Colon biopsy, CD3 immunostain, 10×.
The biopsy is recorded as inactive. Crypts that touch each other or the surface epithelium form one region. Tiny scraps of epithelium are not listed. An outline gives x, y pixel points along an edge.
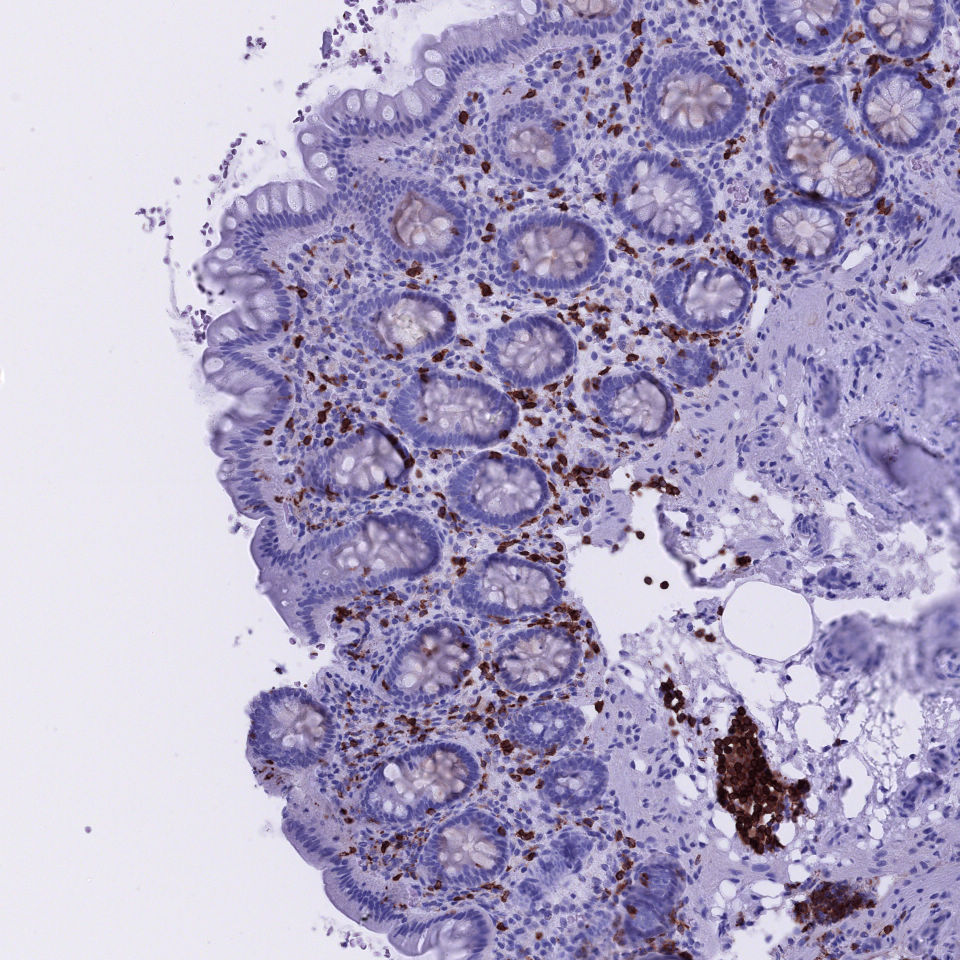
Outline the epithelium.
636,0 490,0 495,14 427,36 415,50 415,80 397,93 353,87 321,103 295,138 305,177 241,195 221,217 219,241 202,272 239,303 207,330 199,368 234,402 210,425 209,443 221,460 217,478 237,512 258,521 250,553 264,592 305,646 326,638 335,606 428,574 441,545 427,519 402,510 369,514 304,541 289,532 275,493 271,439 291,411 292,387 257,355 287,330 295,308 277,254 344,222 396,263 428,265 455,255 467,234 462,209 429,177 386,164 383,152 429,130 481,77 514,68 548,46 616,34
523,99 496,114 490,130 492,150 512,174 544,181 569,163 569,142 562,124 544,103
658,57 645,106 659,133 680,146 698,146 726,137 743,121 748,95 738,78 688,52
760,0 769,29 778,39 805,53 815,52 836,40 852,15 852,0
822,77 782,97 767,132 769,156 796,195 768,210 765,233 778,254 804,263 835,255 844,233 838,211 869,199 885,176 883,159 855,138 841,95
894,66 881,71 866,84 859,113 875,140 907,153 923,145 936,131 943,108 940,94 931,82 915,70
861,0 861,20 873,41 891,55 913,57 922,54 942,30 942,0
498,240 497,256 505,276 533,289 581,287 599,272 606,257 605,242 595,228 560,213 534,213 510,226
617,164 607,178 609,203 640,237 689,246 710,232 714,203 697,173 657,151
453,310 427,293 385,291 362,299 349,314 348,328 375,354 398,359 446,344 456,327
387,412 412,439 435,448 499,443 519,418 516,405 487,382 441,370 414,377 394,394
543,314 516,319 487,334 487,359 511,384 522,388 543,386 563,375 573,362 575,345 569,333
591,384 589,400 611,428 640,440 662,437 670,427 674,416 673,398 665,384 651,373 620,372 598,378
665,276 656,290 659,301 692,329 726,328 738,321 750,300 751,289 739,273 708,260 684,264
698,347 680,349 669,363 669,369 678,381 692,388 705,386 714,378 717,371 715,360 704,349
411,460 396,435 370,423 311,457 304,467 305,481 324,497 365,498 400,484 409,475
449,479 447,494 455,508 490,527 518,526 533,518 549,498 546,477 534,462 499,453 476,457
460,626 439,621 419,632 396,653 382,675 380,691 395,704 419,708 458,689 477,661 475,645
457,588 464,607 491,619 541,614 556,606 562,596 559,582 545,566 498,554 469,570
574,635 558,626 541,626 512,634 496,650 495,668 499,678 517,693 534,693 563,683 573,674 581,657 581,647
256,697 250,705 246,754 264,790 286,801 281,830 300,857 320,872 333,906 366,929 383,934 405,956 433,953 436,959 492,959 491,929 482,913 472,908 433,916 415,913 406,905 404,887 375,880 350,855 312,777 314,768 328,759 336,738 336,724 327,708 299,687 274,687
475,758 452,742 390,755 376,766 358,798 357,812 375,826 406,825 446,808 472,790 479,777
584,718 579,710 560,702 537,704 525,708 514,717 508,734 520,747 535,753 550,754 563,747 579,732 584,724
556,760 538,784 541,799 558,806 580,809 601,798 608,784 608,773 600,761 586,756
495,818 471,809 440,825 424,849 422,864 427,876 441,884 482,885 497,876 508,859 508,841
587,838 572,833 550,844 518,887 517,895 523,907 532,909 547,902 563,881 580,869 592,848
675,861 658,857 638,873 623,905 622,930 632,942 660,939 673,926 684,871
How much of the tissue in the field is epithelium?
About 35%.